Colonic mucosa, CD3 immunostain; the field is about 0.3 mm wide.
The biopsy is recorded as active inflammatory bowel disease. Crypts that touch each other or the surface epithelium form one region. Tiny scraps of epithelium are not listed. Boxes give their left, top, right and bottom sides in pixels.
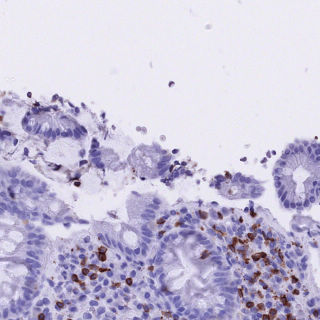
Epithelium makes up about 45% of the tissue, in 8 regions, 4 cut by the border.
Epithelium:
left=0, top=126, right=22, bottom=161
left=22, top=102, right=90, bottom=143
left=0, top=164, right=85, bottom=319
left=90, top=137, right=185, bottom=181
left=91, top=190, right=165, bottom=258
left=151, top=229, right=237, bottom=319
left=206, top=170, right=265, bottom=201
left=272, top=140, right=319, bottom=211